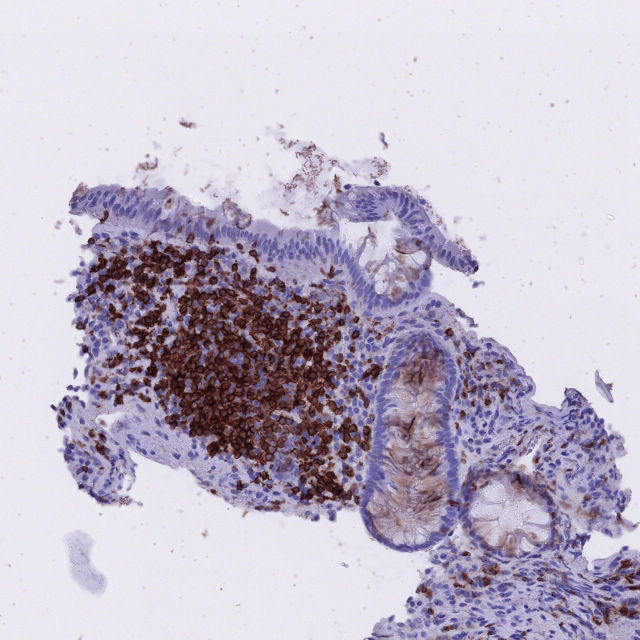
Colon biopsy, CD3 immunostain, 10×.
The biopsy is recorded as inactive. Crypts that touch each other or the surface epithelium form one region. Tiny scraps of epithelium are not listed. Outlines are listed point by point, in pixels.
Epithelium:
69,202 74,214 171,243 234,244 287,277 329,277 370,314 421,300 432,286 434,261 464,274 479,268 476,256 435,223 424,198 399,187 341,192 329,203 324,227 306,230 254,218 231,201 215,209 197,206 169,188 82,185
399,338 377,393 360,501 371,536 397,552 421,552 444,539 460,519 467,537 497,558 521,561 549,550 558,538 559,514 538,481 488,467 473,469 461,480 462,459 451,426 458,382 453,355 427,332
Epithelium makes up about 25% of the tissue, in 2 regions.